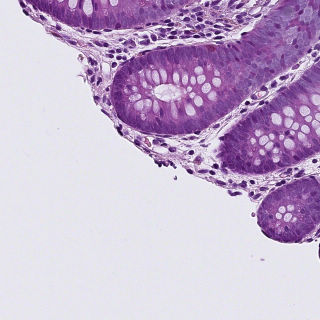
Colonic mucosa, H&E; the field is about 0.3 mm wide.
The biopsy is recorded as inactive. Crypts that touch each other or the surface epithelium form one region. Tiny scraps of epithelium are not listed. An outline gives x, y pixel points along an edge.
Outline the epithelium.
(25, 0) (60, 22) (91, 30) (129, 30) (201, 0)
(319, 0) (280, 0) (235, 41) (157, 48) (129, 60) (113, 80) (113, 108) (145, 134) (203, 131) (306, 54) (319, 31)
(319, 61) (232, 127) (219, 150) (224, 166) (263, 176) (319, 153)
(319, 178) (294, 181) (264, 199) (257, 211) (257, 223) (265, 235) (284, 244) (296, 244) (319, 224)
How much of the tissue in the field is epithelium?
About 60%.